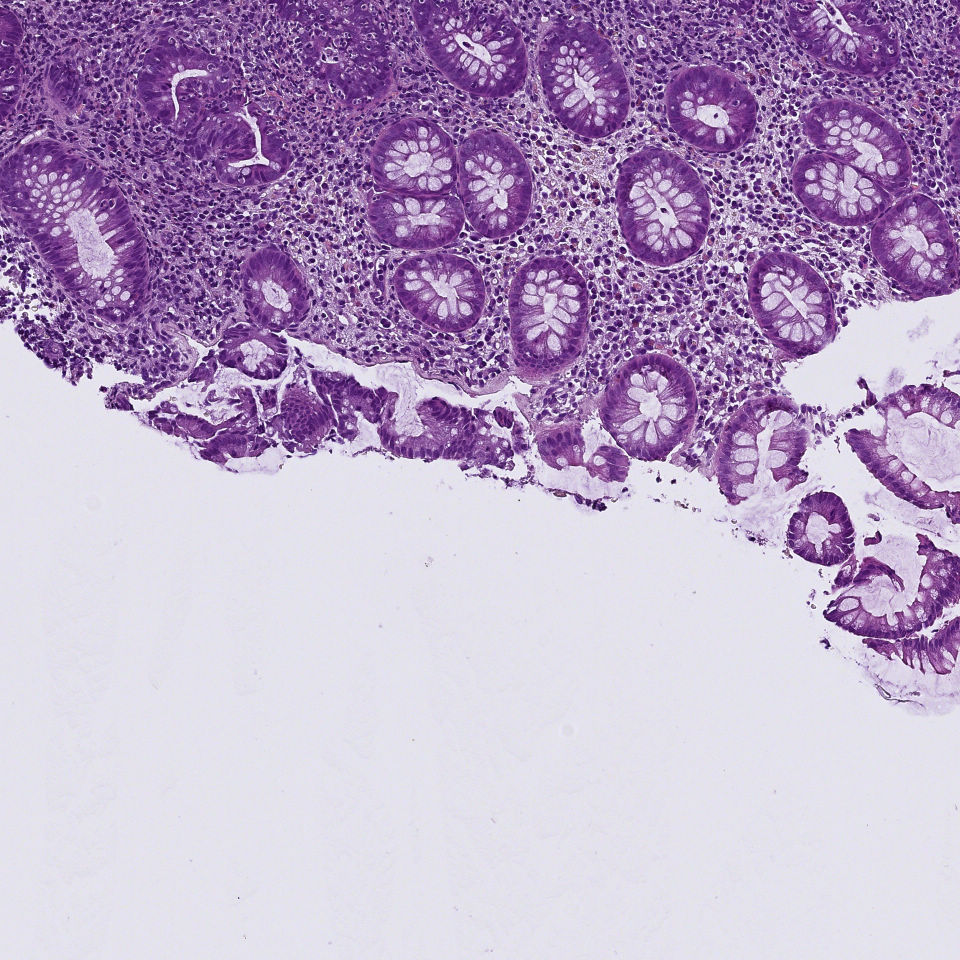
Colon biopsy, H&E, 10×.
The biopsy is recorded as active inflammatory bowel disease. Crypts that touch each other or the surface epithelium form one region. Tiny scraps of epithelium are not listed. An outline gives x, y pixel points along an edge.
Epithelium:
0,7 1,123 8,117 15,106 23,87 23,68 18,58 18,48 23,35 23,29 15,13
58,62 47,72 47,87 54,102 63,110 72,112 85,99 84,86 73,67
159,37 138,79 138,97 150,116 180,136 184,148 206,160 228,185 250,188 283,176 291,152 232,64 175,38
265,0 292,37 301,63 331,96 362,108 389,93 396,74 394,54 371,0
372,154 375,197 368,220 379,239 396,248 447,244 466,217 480,234 503,237 531,210 530,167 517,146 493,130 478,131 457,148 433,121 411,118 394,124
413,3 425,50 452,82 487,98 509,95 523,84 529,71 527,51 517,27 503,14 474,0
559,20 538,53 546,102 573,132 592,139 607,136 622,126 629,111 625,72 609,43 592,27
684,71 667,92 669,120 676,132 692,145 713,153 729,152 747,142 758,118 752,94 736,78 715,67; excluding 699,111 703,107 715,107 724,114 727,119 727,123 723,126 710,125 699,118
715,0 721,7 732,14 745,13 752,8 755,0
788,0 793,37 830,67 876,77 897,64 899,44 873,15 870,0
815,105 805,128 816,150 793,173 800,201 824,221 845,227 873,222 871,247 888,274 918,299 946,295 959,275 959,250 942,211 920,194 885,211 912,173 897,129 846,99
923,0 925,15 932,30 950,50 959,55 959,0
959,117 953,126 950,136 950,159 953,164 955,178 959,185
23,145 0,168 0,201 79,305 114,324 135,317 148,302 150,273 125,197 92,161 56,142; excluding 76,213 89,213 112,252 112,265 104,276 93,274 81,261 79,243 70,225 70,219
286,254 266,248 244,265 241,290 248,320 223,333 219,353 211,352 207,363 193,370 191,381 212,382 218,362 259,381 282,375 290,348 281,332 299,323 310,303 306,281
406,261 396,272 395,289 412,315 448,333 465,331 477,322 487,291 480,271 471,262 445,253 425,254
649,147 627,160 620,172 618,211 633,253 649,264 667,267 698,251 712,208 706,187 688,164 667,150
768,254 753,269 748,288 758,323 789,356 816,354 838,330 832,295 822,277 795,255
145,420 149,427 168,434 207,440 203,457 221,466 230,460 263,456 275,434 289,451 296,447 313,452 331,428 345,438 356,437 360,419 372,424 382,446 401,458 468,461 504,469 527,449 523,425 512,411 504,407 471,411 438,397 424,400 416,409 422,426 419,434 401,431 392,392 383,387 365,387 340,372 317,371 312,377 314,392 297,389 288,393 280,412 266,421 257,416 251,391 240,389 237,392 244,412 228,420 226,430 217,437 215,426 166,401 148,412
562,257 541,257 525,265 509,295 514,368 518,376 532,381 566,369 577,358 589,326 586,283
687,370 660,354 634,358 599,401 603,427 613,442 588,447 581,427 565,424 536,438 541,458 554,469 583,468 607,483 622,482 632,459 664,459 689,435 698,409
857,382 861,388 867,390 865,404 868,407 873,405 885,419 891,411 897,411 904,418 924,413 949,428 954,428 959,423 959,395 944,386 909,385 890,393 878,402 862,378
785,398 763,397 749,401 724,430 714,467 723,493 732,503 745,499 741,488 752,483 758,473 761,461 758,435 770,422 777,423 783,416 789,420 773,431 768,449 781,453 785,459 772,468 772,474 776,481 786,482 790,487 799,484 804,473 799,465 807,449 809,435 797,408
807,496 791,517 787,543 794,553 808,562 839,567 831,587 833,590 840,589 841,593 830,603 828,619 836,626 863,637 867,645 881,655 890,657 893,652 912,668 914,663 918,663 923,672 923,667 929,665 934,672 947,674 959,656 959,616 932,637 915,638 914,635 927,629 946,609 959,602 959,557 938,547 926,536 919,535 918,553 925,558 915,600 905,610 892,615 875,615 855,593 879,577 896,581 895,572 873,556 864,557 861,563 858,562 854,554 854,525 838,496 831,492
848,433 846,439 853,451 874,477 890,491 920,509 944,510 951,521 959,525 959,493 934,491 891,453 886,427 878,436 868,429 853,428
Epithelium makes up about 45% of the tissue, in 25 regions, 12 cut by the border.